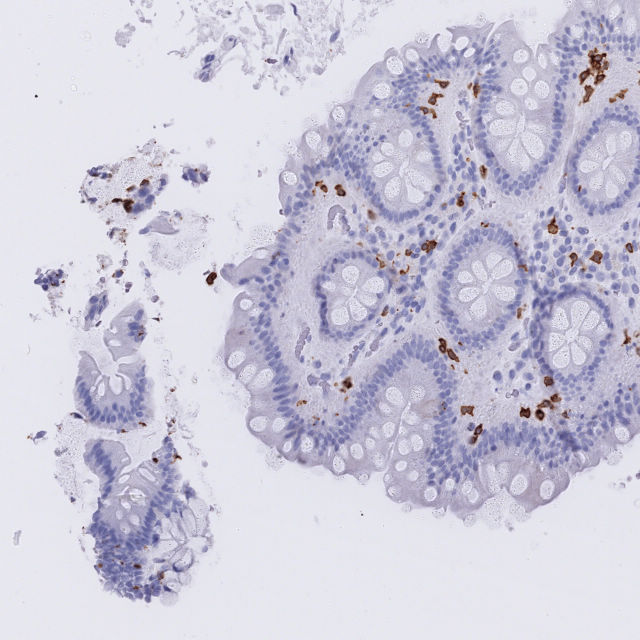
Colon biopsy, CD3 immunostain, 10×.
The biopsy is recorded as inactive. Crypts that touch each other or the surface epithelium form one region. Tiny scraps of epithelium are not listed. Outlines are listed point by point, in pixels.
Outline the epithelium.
639,0 570,0 535,51 513,19 495,28 493,21 451,26 445,51 437,34 391,47 349,99 301,135 277,178 286,219 273,242 220,270 243,289 220,358 248,396 253,437 290,463 336,478 381,472 391,501 459,519 503,496 532,513 634,441 639,374 622,370 614,309 586,284 549,295 528,328 530,358 564,405 561,419 515,416 470,431 458,375 426,332 395,342 334,409 307,394 293,350 296,253 331,191 352,192 396,227 442,200 450,178 436,108 439,92 457,79 468,83 473,142 501,199 538,199 561,169 558,189 577,214 600,225 622,217 639,197 639,109 608,104 576,127 586,59 639,66
358,245 338,248 310,282 318,337 335,348 352,344 367,331 396,285 393,271
490,218 471,224 451,245 433,291 441,333 478,362 523,316 531,278 523,239
136,300 119,312 103,333 103,344 119,365 116,372 105,373 92,354 85,351 78,362 73,385 75,406 84,421 119,436 142,431 155,420 154,381 147,375 146,360 139,353 148,334 148,317 144,306
105,291 95,293 88,300 88,307 84,317 83,326 87,332 98,324 101,315 109,306 108,294
171,434 135,467 126,446 112,438 90,439 82,454 98,478 87,528 96,567 109,591 132,602 176,599 197,563 189,543 210,530 205,502 181,481 183,458
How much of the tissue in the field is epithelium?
About 70%.